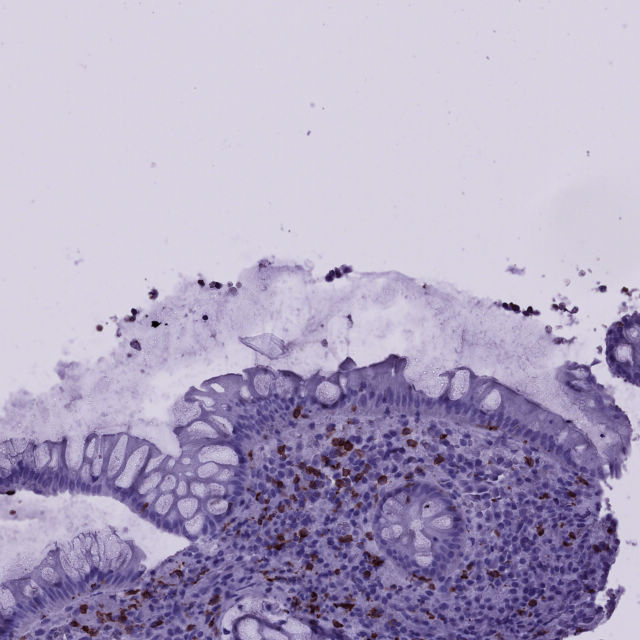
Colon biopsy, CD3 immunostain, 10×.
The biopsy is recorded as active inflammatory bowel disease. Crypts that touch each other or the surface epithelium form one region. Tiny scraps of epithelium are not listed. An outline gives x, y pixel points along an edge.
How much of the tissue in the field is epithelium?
About 35%.
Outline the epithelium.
634,429 590,366 567,362 555,380 590,430 465,364 441,372 435,388 413,376 411,362 400,355 366,366 348,356 336,369 310,375 257,364 213,376 174,404 176,453 129,428 93,430 82,438 77,453 68,436 1,438 0,495 111,499 158,530 196,543 215,536 236,514 247,492 252,453 300,429 314,414 380,422 397,417 446,421 525,444 597,483 621,476
612,327 606,340 606,356 614,375 639,387 639,314
416,481 381,496 371,528 398,572 430,583 460,564 466,551 467,528 448,493
144,552 119,536 120,549 112,556 97,529 79,533 66,545 55,543 31,571 13,574 0,584 1,592 8,592 12,601 8,606 0,601 0,639 22,639 38,620 90,592 127,591 136,586 146,572
228,639 353,639 344,631 327,627 307,615 292,613 273,619 255,610 249,610 231,622